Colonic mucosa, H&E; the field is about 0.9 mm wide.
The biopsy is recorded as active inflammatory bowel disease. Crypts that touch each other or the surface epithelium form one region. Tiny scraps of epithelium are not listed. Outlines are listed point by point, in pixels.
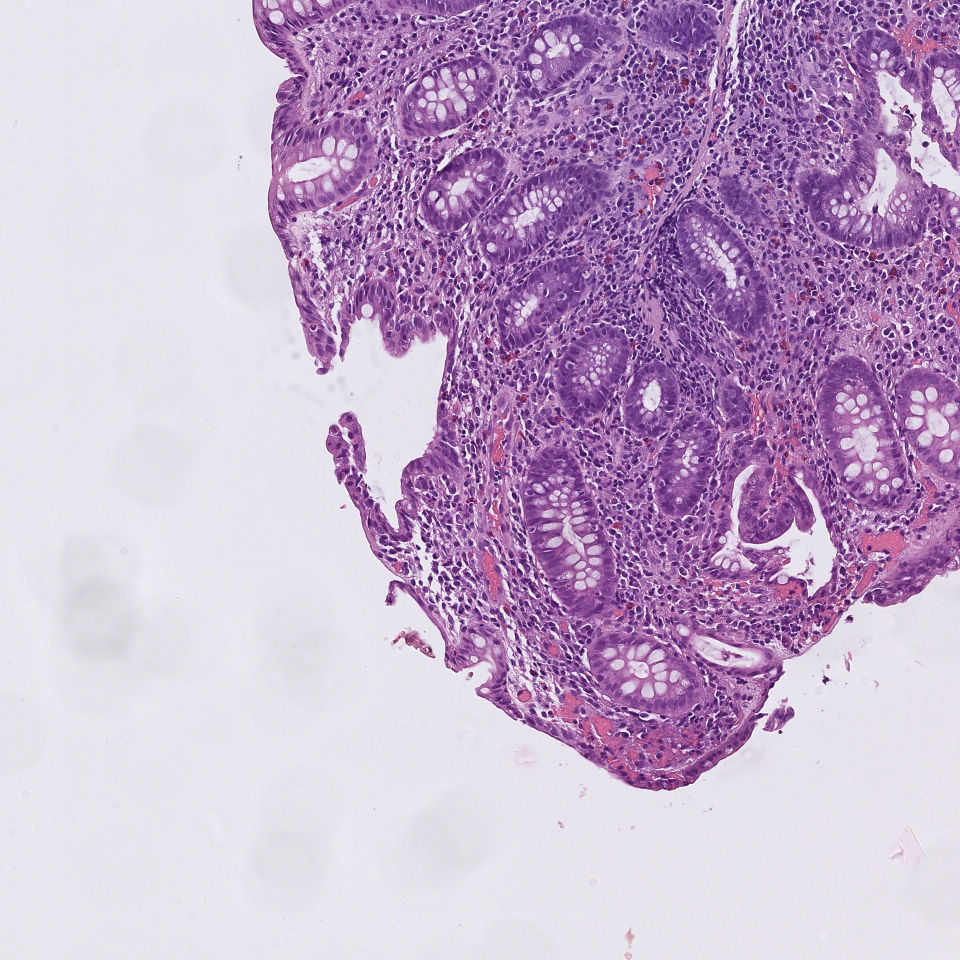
Epithelium makes up about 35% of the tissue, in 21 regions, 5 cut by the border.
Epithelium:
253,0 252,16 260,39 273,54 285,61 291,74 279,87 276,96 278,106 271,129 272,179 267,197 268,214 287,261 294,300 317,373 328,373 336,354 344,356 351,325 361,318 378,321 386,349 396,356 405,354 416,339 426,343 433,340 437,332 447,337 436,432 427,451 403,471 401,498 394,507 398,519 396,529 389,524 380,505 370,495 371,487 364,480 367,454 357,417 345,412 338,423 329,428 326,447 333,456 336,479 345,486 359,511 370,549 376,553 378,535 388,535 405,543 411,540 419,514 421,491 432,480 456,476 461,468 455,427 444,406 458,342 453,333 455,324 445,313 431,317 407,314 398,305 394,286 377,278 360,286 342,307 339,314 341,343 338,346 326,329 301,270 294,266 296,249 292,226 299,215 315,212 347,197 367,175 375,158 376,142 366,122 349,114 327,122 309,122 305,119 303,101 310,86 310,75 296,50 295,37 307,27 361,0; excluding 335,161 329,170 309,180 293,181 288,177 288,171 295,164 319,158
381,11 389,16 398,13 452,16 492,0 379,0
494,66 480,56 471,56 425,72 400,104 404,134 412,139 437,135 471,119 486,106 496,89 498,74
619,27 587,15 556,18 541,26 517,66 519,95 540,101 560,91 617,38
717,21 704,7 685,3 655,11 641,31 649,43 680,54 700,48 713,38
868,31 854,49 856,84 845,113 852,137 849,158 833,171 804,172 801,199 824,234 885,252 915,244 934,213 959,237 959,196 926,182 912,166 906,135 886,130 881,74 898,79 921,106 922,133 959,174 959,55 936,51 911,57 888,33; excluding 880,150 883,150 895,165 898,178 888,197 888,204 883,215 879,213 879,207 876,204 870,211 867,210 867,199 872,192 878,173 878,153; excluding 936,80 939,80 942,83 954,105 951,115 956,119 952,132 946,130 946,126 943,123 933,99 933,84
497,150 486,147 462,153 429,181 421,198 421,211 429,225 443,232 454,231 479,214 500,187 507,169
609,175 596,165 564,165 526,180 478,229 485,259 513,263 572,228 610,196
686,205 677,215 676,235 692,280 719,318 750,338 770,317 767,281 740,236 698,202
724,177 720,186 720,193 725,203 740,217 751,217 759,207 754,196 738,181
585,260 569,257 550,261 516,286 499,304 500,354 535,341 580,301 590,281 590,269
617,328 602,325 589,329 572,345 559,364 556,375 558,398 567,413 577,421 602,411 627,369 631,348 628,339
653,363 635,374 625,393 624,417 646,437 671,431 659,456 655,493 660,508 676,517 687,514 706,490 719,438 702,415 688,415 672,425 678,411 677,383 669,369
728,381 722,389 721,405 726,415 727,428 738,431 750,424 753,411 751,403 741,388 734,382
830,366 818,401 820,428 841,482 856,499 880,511 906,506 910,482 901,436 933,473 959,485 959,390 926,369 909,372 898,386 893,415 863,361 844,356
549,447 531,461 521,488 531,548 563,604 584,618 604,617 617,583 612,549 577,461
739,440 731,450 731,464 727,469 727,511 720,516 710,542 704,547 701,569 707,577 717,581 776,580 791,561 789,549 779,545 770,549 757,546 779,538 793,525 802,532 812,527 816,516 805,490 808,488 818,502 836,550 829,578 813,595 817,599 830,595 845,549 815,471 791,465 786,476 790,488 781,502 769,509 774,456 761,439 746,437; excluding 752,466 753,467 752,472 745,479 745,481 740,487 739,506 737,511 737,518 739,522 737,544 729,555 727,554 720,555 719,552 727,544 728,533 733,528 732,515 730,511 733,508 734,505 734,496 733,493 734,492 735,481 743,471 749,466
384,600 387,605 392,605 397,596 397,588 414,599 441,633 444,641 444,664 448,669 456,673 480,662 487,662 491,665 489,670 491,676 476,689 478,696 492,702 513,720 519,720 524,725 573,748 598,768 605,769 610,775 636,788 669,791 689,785 701,773 735,752 750,737 756,723 755,720 764,715 759,710 769,689 783,673 781,662 769,649 727,638 706,628 698,621 685,617 678,618 672,625 672,631 680,644 698,662 727,676 755,676 769,669 774,669 776,674 765,688 759,703 749,714 744,725 723,743 671,778 648,779 628,773 618,766 606,762 589,744 565,727 536,718 521,710 509,694 508,652 502,636 495,629 485,624 476,623 465,628 458,640 412,589 397,580 391,581 388,585; excluding 696,639 709,638 733,648 758,653 761,659 750,667 718,664 706,659 696,649
588,653 591,671 601,690 629,707 675,714 693,706 701,696 701,683 692,665 651,637 609,632
959,513 937,534 896,558 875,589 863,597 864,602 880,607 904,603 923,591 936,576 958,570
792,707 783,704 774,709 766,720 766,723 762,729 767,732 772,732 780,729 787,721 794,717 794,711